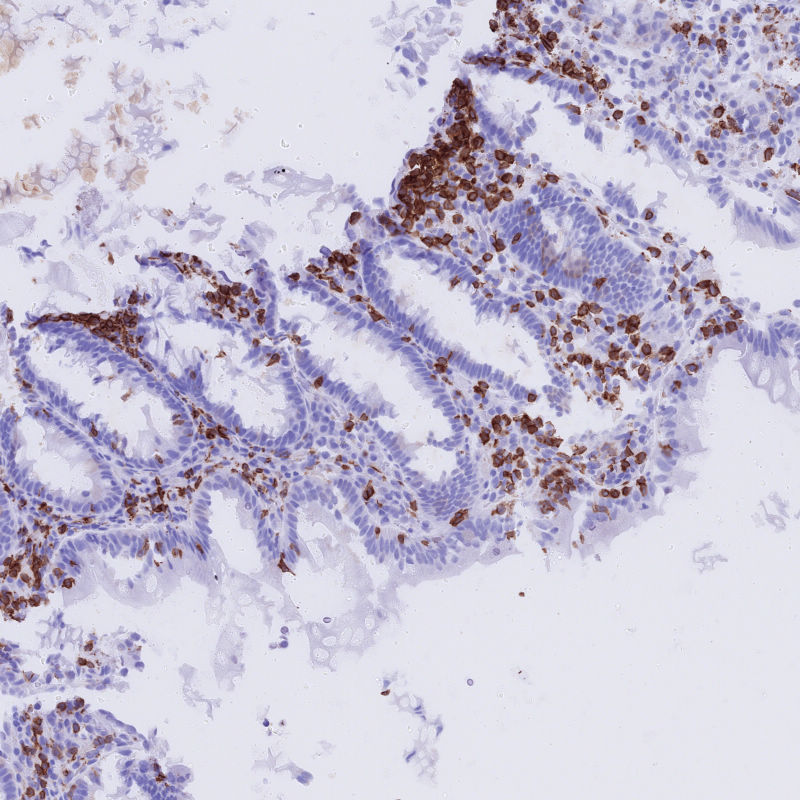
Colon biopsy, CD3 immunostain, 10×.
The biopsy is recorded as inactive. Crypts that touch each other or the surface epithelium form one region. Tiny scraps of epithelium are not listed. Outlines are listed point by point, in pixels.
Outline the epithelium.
(12, 0) (0, 0) (0, 49) (5, 43) (7, 32) (11, 27) (11, 15) (8, 9) (13, 4)
(469, 78) (465, 82) (467, 110) (474, 123) (492, 143) (512, 154) (524, 152) (524, 142) (537, 131) (537, 122) (533, 114) (539, 110) (541, 102) (538, 101) (522, 114) (511, 102) (503, 106) (502, 112) (497, 113) (487, 104) (492, 96) (492, 85) (474, 83)
(472, 66) (480, 77) (485, 76) (490, 80) (504, 74) (514, 81) (521, 80) (527, 85) (539, 83) (546, 87) (554, 108) (565, 114) (571, 126) (582, 123) (584, 138) (598, 151) (603, 149) (604, 133) (600, 126) (603, 120) (596, 110) (600, 95) (590, 85) (527, 64) (480, 60)
(573, 0) (566, 18) (573, 30) (605, 47) (614, 47) (630, 25) (631, 38) (626, 44) (649, 51) (646, 59) (633, 58) (628, 66) (633, 89) (654, 90) (680, 82) (694, 62) (693, 47) (680, 25) (645, 0) (639, 0) (629, 14) (615, 0)
(605, 122) (614, 130) (623, 125) (630, 139) (625, 148) (627, 153) (643, 153) (647, 167) (658, 162) (668, 166) (685, 184) (693, 187) (704, 185) (708, 198) (718, 209) (731, 202) (731, 224) (736, 239) (751, 241) (760, 248) (790, 250) (799, 246) (799, 186) (793, 184) (796, 175) (789, 175) (783, 182) (770, 212) (766, 213) (761, 207) (752, 206) (734, 194) (726, 178) (729, 164) (726, 155) (709, 139) (696, 136) (688, 123) (679, 121) (666, 128) (633, 108) (616, 120)
(547, 323) (515, 296) (496, 298) (455, 258) (419, 244) (376, 213) (354, 186) (321, 198) (335, 209) (351, 208) (343, 232) (360, 260) (366, 295) (381, 318) (358, 310) (308, 274) (283, 276) (283, 289) (324, 306) (323, 320) (333, 322) (337, 334) (365, 336) (366, 343) (388, 360) (398, 357) (413, 388) (441, 411) (450, 434) (439, 440) (431, 432) (426, 443) (453, 452) (456, 464) (450, 474) (444, 472) (434, 482) (424, 471) (409, 467) (422, 443) (410, 442) (402, 431) (386, 430) (379, 417) (394, 419) (398, 413) (377, 384) (356, 391) (341, 376) (332, 379) (334, 360) (313, 354) (312, 341) (298, 333) (303, 320) (311, 323) (310, 333) (319, 326) (301, 313) (280, 315) (278, 304) (292, 301) (282, 298) (262, 255) (262, 227) (248, 224) (234, 247) (247, 261) (246, 274) (264, 306) (267, 332) (293, 346) (293, 359) (284, 349) (264, 343) (246, 325) (210, 308) (172, 252) (154, 248) (136, 255) (140, 273) (152, 267) (168, 281) (162, 287) (154, 277) (148, 287) (136, 276) (133, 286) (119, 287) (114, 295) (116, 304) (131, 313) (142, 363) (65, 313) (29, 314) (22, 325) (25, 335) (13, 327) (0, 329) (2, 358) (12, 361) (26, 384) (60, 412) (57, 415) (37, 403) (26, 405) (22, 414) (13, 406) (3, 413) (0, 446) (6, 472) (17, 486) (78, 516) (114, 510) (124, 489) (98, 446) (143, 471) (171, 466) (194, 437) (182, 395) (243, 442) (284, 457) (308, 426) (296, 366) (316, 391) (370, 430) (438, 531) (412, 536) (382, 526) (354, 482) (340, 475) (307, 476) (294, 483) (276, 520) (243, 479) (217, 472) (198, 488) (185, 526) (112, 530) (68, 540) (56, 555) (48, 578) (51, 586) (61, 593) (64, 607) (88, 598) (98, 586) (126, 604) (150, 606) (180, 586) (184, 576) (204, 586) (209, 597) (218, 597) (227, 562) (211, 536) (212, 491) (219, 491) (224, 500) (237, 500) (240, 527) (253, 533) (261, 570) (254, 576) (240, 575) (245, 591) (257, 595) (265, 582) (282, 592) (283, 575) (296, 576) (301, 559) (314, 572) (335, 569) (342, 562) (342, 587) (354, 591) (351, 613) (360, 621) (373, 615) (381, 624) (396, 614) (397, 589) (403, 584) (415, 587) (432, 575) (459, 575) (475, 562) (490, 565) (517, 554) (514, 514) (483, 508) (485, 476) (465, 419) (447, 385) (419, 350) (521, 406) (544, 397) (560, 418) (571, 413) (574, 385) (555, 354); excluding (104, 558) (109, 555) (113, 559) (121, 557) (127, 560) (136, 559) (143, 562) (141, 569) (135, 573) (132, 578) (128, 576) (124, 579) (116, 579) (114, 577) (115, 571); excluding (353, 536) (359, 538) (358, 541) (364, 547) (365, 553) (368, 556) (373, 556) (377, 564) (385, 565) (388, 568) (389, 578) (382, 586) (377, 588) (374, 587) (366, 566) (349, 546) (349, 543) (354, 540) (352, 538); excluding (302, 520) (310, 522) (312, 526) (317, 522) (320, 522) (332, 533) (331, 535) (323, 535) (321, 537) (315, 537) (311, 540) (317, 545) (323, 557) (323, 564) (321, 566) (319, 566) (315, 561) (307, 545) (308, 541) (304, 540) (298, 532) (298, 524); excluding (25, 417) (42, 427) (49, 451) (63, 456) (72, 466) (82, 465) (85, 468) (84, 474) (91, 481) (89, 489) (71, 489) (66, 493) (62, 488) (52, 488) (41, 480) (33, 468) (35, 462) (22, 454) (26, 440) (19, 425); excluding (213, 360) (222, 359) (224, 361) (221, 367) (232, 380) (246, 375) (266, 395) (274, 393) (270, 388) (272, 385) (282, 387) (281, 392) (285, 405) (283, 408) (274, 407) (271, 410) (273, 414) (280, 414) (283, 417) (283, 421) (277, 423) (276, 431) (273, 426) (269, 428) (265, 425) (250, 425) (246, 427) (241, 415) (235, 410) (233, 404) (228, 401) (212, 400) (210, 378); excluding (236, 335) (242, 339) (242, 341) (247, 347) (246, 352) (240, 360) (240, 363) (243, 364) (248, 362) (249, 367) (251, 369) (255, 368) (258, 369) (261, 366) (263, 366) (265, 368) (265, 370) (262, 371) (258, 376) (248, 375) (247, 371) (245, 369) (243, 369) (233, 363) (231, 358) (231, 351) (233, 349) (238, 349) (238, 346) (234, 339) (234, 337); excluding (32, 345) (44, 335) (47, 353) (63, 349) (74, 364) (87, 368) (95, 385) (121, 380) (124, 400) (140, 392) (158, 398) (170, 412) (170, 436) (163, 436) (150, 421) (147, 428) (139, 433) (137, 443) (131, 445) (125, 435) (111, 429) (108, 422) (102, 420) (102, 414) (92, 412) (83, 416) (81, 409) (84, 402) (71, 399) (59, 383) (40, 374) (29, 355); excluding (161, 320) (165, 318) (174, 325) (184, 324) (189, 320) (195, 323) (203, 322) (210, 328) (221, 331) (223, 338) (218, 344) (217, 353) (211, 356) (207, 351) (194, 347) (187, 354) (184, 348) (175, 345); excluding (382, 262) (396, 254) (403, 260) (418, 263) (421, 271) (446, 283) (448, 291) (457, 289) (466, 294) (478, 322) (492, 318) (503, 325) (515, 322) (536, 342) (550, 383) (538, 392) (517, 382) (516, 375) (478, 362) (462, 345) (446, 340) (426, 309) (420, 306) (410, 309) (413, 305) (405, 291) (393, 288) (394, 277)
(490, 217) (494, 233) (520, 265) (596, 312) (631, 317) (657, 298) (648, 257) (610, 232) (583, 199) (553, 181) (539, 179)
(601, 188) (601, 195) (609, 206) (631, 220) (640, 220) (649, 225) (657, 221) (658, 210) (665, 206) (664, 200) (667, 197) (666, 193) (660, 192) (655, 201) (640, 211) (633, 196) (633, 183) (623, 186) (620, 181) (614, 183) (608, 180)
(799, 322) (778, 319) (763, 330) (744, 320) (717, 326) (707, 345) (676, 364) (662, 383) (656, 412) (660, 438) (651, 469) (632, 485) (590, 502) (576, 540) (570, 527) (581, 500) (561, 491) (540, 490) (523, 501) (522, 506) (533, 515) (531, 524) (542, 552) (547, 555) (557, 550) (570, 558) (576, 550) (584, 559) (640, 521) (662, 515) (662, 505) (675, 487) (686, 490) (696, 480) (697, 474) (683, 466) (685, 460) (706, 450) (698, 432) (702, 418) (697, 420) (694, 414) (699, 409) (692, 404) (703, 402) (721, 351) (738, 351) (737, 361) (752, 386) (763, 390) (771, 403) (798, 412) (799, 393) (791, 375) (796, 374) (799, 382)
(0, 481) (0, 558) (1, 558) (12, 549) (16, 539) (17, 527) (15, 516) (11, 507) (9, 498)
(0, 692) (26, 698) (40, 692) (60, 691) (74, 686) (77, 679) (81, 679) (84, 687) (102, 691) (113, 687) (115, 677) (123, 669) (143, 668) (143, 638) (137, 632) (118, 629) (100, 636) (93, 630) (84, 639) (84, 631) (67, 623) (64, 612) (58, 610) (45, 621) (47, 629) (39, 635) (41, 648) (53, 647) (57, 650) (48, 656) (46, 671) (41, 676) (0, 664)
(0, 741) (0, 797) (1, 799) (17, 799) (18, 788) (15, 777) (8, 764)
(98, 762) (92, 765) (70, 787) (68, 791) (69, 799) (96, 799) (95, 793) (98, 790) (102, 791) (104, 789) (102, 780) (103, 770)
(118, 750) (115, 768) (120, 785) (110, 795) (112, 799) (193, 799) (185, 790) (193, 778) (188, 767) (163, 767) (153, 758) (138, 759) (130, 749)
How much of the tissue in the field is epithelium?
About 45%.